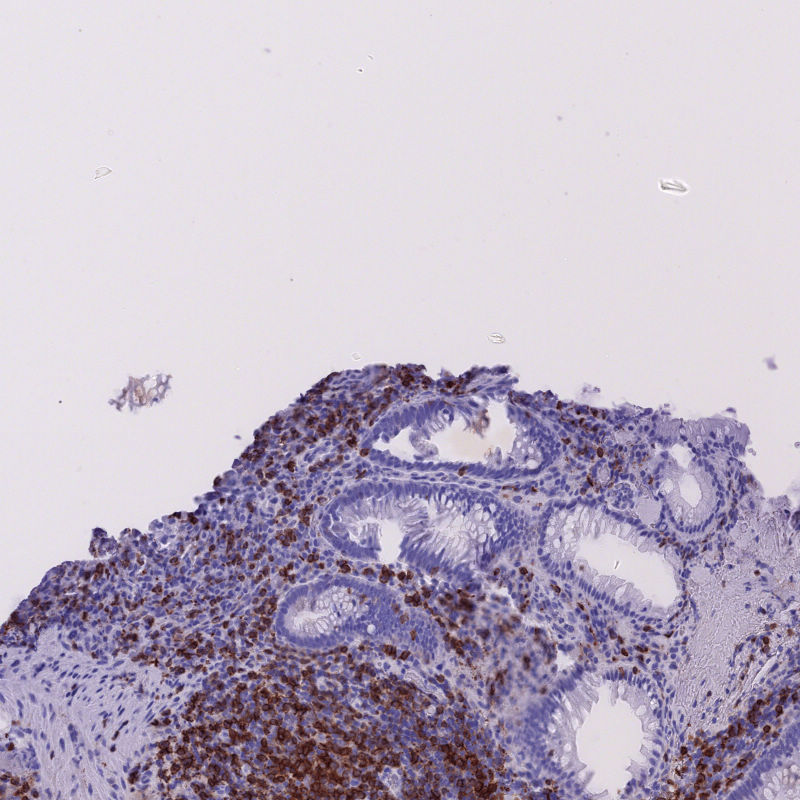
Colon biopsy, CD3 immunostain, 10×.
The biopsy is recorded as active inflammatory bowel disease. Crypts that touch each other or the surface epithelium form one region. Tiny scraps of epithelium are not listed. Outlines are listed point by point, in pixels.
Epithelium:
565,446 542,419 509,401 519,378 507,373 469,397 432,396 390,412 364,434 358,453 389,470 507,484 542,476; excluding 431,440 457,421 461,421 464,430 477,435 485,449 480,453 478,460 449,460 440,457 438,447; excluding 502,404 505,408 506,417 509,420 510,425 505,426 498,431 494,438 490,440 487,436 487,433 491,428 491,418 488,407 492,402
751,433 729,417 681,420 654,412 642,426 662,449 648,481 655,506 648,520 587,496 554,498 529,511 470,488 392,480 350,487 327,507 320,530 346,556 372,560 382,551 379,523 390,521 402,533 400,559 468,591 479,591 483,574 501,559 534,559 544,574 624,619 665,620 672,605 655,604 632,583 595,570 579,555 580,543 609,534 641,553 682,562 681,550 663,534 670,525 693,537 713,524 726,503 725,463 748,454
276,615 278,633 302,649 328,649 347,640 365,639 405,647 429,658 440,646 439,631 431,619 406,609 388,588 347,576 327,577 293,589
597,656 575,664 527,702 515,732 523,752 575,799 613,799 606,789 591,789 595,773 580,759 577,728 602,688 627,703 641,723 640,759 628,768 630,778 623,790 627,795 646,786 667,749 667,709 659,686 637,669 607,666
799,719 726,799 799,799
Epithelium makes up about 25% of the tissue, in 5 regions, 2 cut by the border.